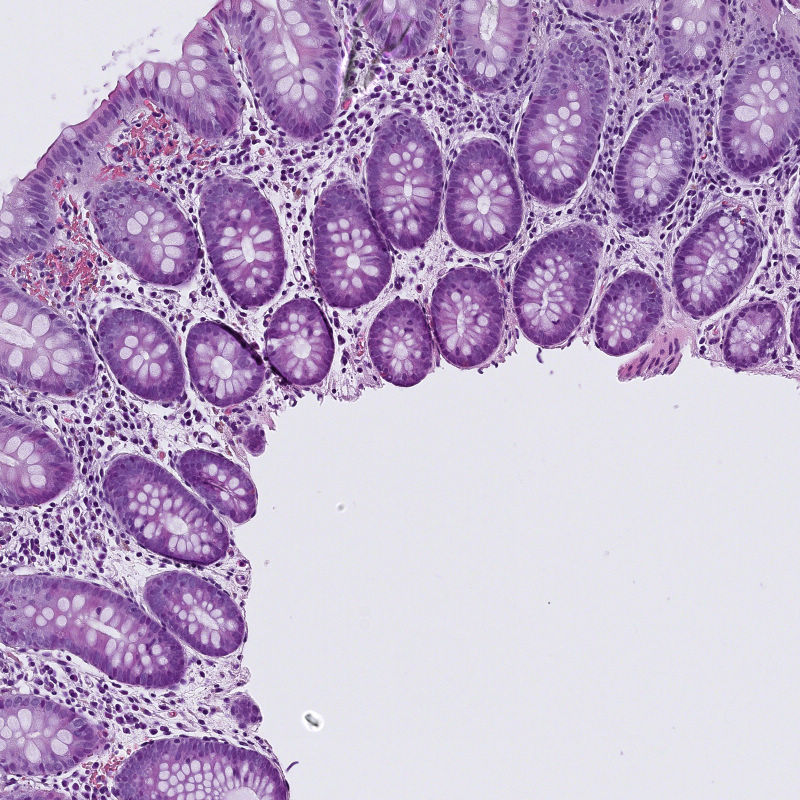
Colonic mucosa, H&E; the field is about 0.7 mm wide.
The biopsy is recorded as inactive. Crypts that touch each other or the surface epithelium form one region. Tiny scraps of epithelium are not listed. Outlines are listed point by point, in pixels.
Epithelium:
329,0 275,0 274,6 220,0 184,40 176,61 146,60 121,78 15,185 0,211 0,320 34,343 0,337 0,379 65,398 95,379 97,363 85,337 11,277 17,261 53,245 64,191 91,216 103,250 145,282 174,287 195,275 202,256 198,237 172,201 141,179 94,177 102,152 136,112 159,108 198,140 228,136 245,106 225,58 231,45 245,59 269,118 300,141 322,138 337,111 342,59
407,112 383,122 366,164 373,213 357,190 340,180 321,195 316,207 314,280 335,307 352,310 374,300 393,269 387,243 403,250 423,247 437,226 443,157 424,124
351,0 369,37 400,61 428,47 440,19 440,0
457,0 450,24 454,64 477,92 497,91 523,60 532,25 531,0
578,30 550,48 516,141 523,182 538,201 552,207 571,198 586,180 611,93 603,48
579,0 595,12 612,16 624,12 643,0
673,100 644,115 616,164 613,211 638,233 648,230 682,194 695,161 694,121 687,107
731,0 703,0 701,5 693,0 660,0 656,52 666,75 688,81 711,67 723,46
799,0 745,0 753,30 727,79 718,126 724,162 743,179 774,167 799,138
218,177 206,186 200,200 200,223 212,269 238,305 245,309 264,306 278,294 286,277 279,218 255,188 237,179
478,139 461,151 450,173 445,224 460,248 487,254 515,237 524,205 509,156 492,141
590,224 568,225 550,232 535,244 516,271 512,288 514,312 523,333 537,345 562,343 583,320 597,282 603,247 599,231
727,204 699,223 674,259 676,298 685,312 698,319 713,316 750,280 762,250 753,221
102,319 99,342 110,369 143,399 178,398 186,383 186,364 201,395 222,408 250,399 265,379 265,365 253,346 219,321 204,321 189,332 184,361 170,331 151,314 117,308
298,298 273,316 265,333 265,357 283,383 308,387 328,375 336,344 322,310 314,302
489,272 474,266 452,269 438,283 427,309 407,299 383,309 368,335 378,373 398,387 417,385 432,367 435,347 465,370 486,361 501,341 506,314
641,271 629,271 616,280 597,309 594,325 597,345 611,356 623,356 641,346 664,314 662,291 651,276
775,304 747,305 735,315 722,344 723,356 729,365 748,370 765,362 769,351 777,344 785,321
0,405 0,454 6,457 0,459 0,505 23,509 57,498 75,475 69,451
114,462 103,484 106,499 138,544 193,567 226,556 226,526 173,475 135,454
186,452 179,463 183,477 222,515 236,523 247,521 258,503 248,473 218,453 205,449
251,425 242,435 242,444 252,456 259,456 265,451 267,444 266,434 260,426
246,625 227,592 184,571 161,573 145,586 144,599 159,623 102,585 67,576 0,576 2,644 69,652 118,682 148,690 170,688 184,677 181,642 219,658 240,647
0,697 0,774 56,775 97,752 95,728 71,708 31,694
114,787 118,799 239,799 239,790 251,790 258,799 290,799 288,785 265,756 199,737 144,746 125,762
231,702 229,711 237,721 248,726 253,726 260,722 262,718 261,710 253,700 247,697 239,697
0,792 0,799 70,799 50,790 20,789 14,792
Epithelium makes up about 60% of the tissue, in 27 regions, 11 cut by the border.